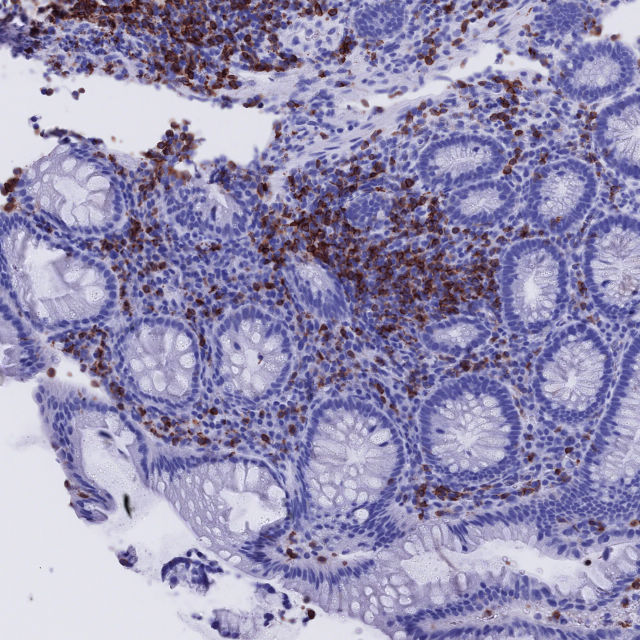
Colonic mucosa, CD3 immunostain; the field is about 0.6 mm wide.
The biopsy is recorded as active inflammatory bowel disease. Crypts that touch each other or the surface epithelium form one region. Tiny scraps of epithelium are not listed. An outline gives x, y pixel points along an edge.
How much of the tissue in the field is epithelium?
About 45%.
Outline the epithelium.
406,9 397,1 377,3 360,12 352,25 361,38 377,42 400,31 406,20
586,14 575,3 561,3 549,10 544,17 543,25 551,34 565,35 578,28 585,20
631,49 618,40 586,43 560,63 557,85 571,99 587,102 624,89 636,75
639,94 607,106 594,126 595,140 606,161 634,179 639,179
14,169 17,206 0,210 0,382 37,381 32,398 79,518 98,525 117,506 88,470 91,436 202,542 163,566 170,587 205,594 223,563 253,579 263,603 275,582 389,639 639,639 621,626 519,615 454,623 511,608 593,613 639,582 639,528 628,523 639,502 639,334 576,478 458,521 408,515 393,505 406,462 399,433 353,397 312,413 290,486 257,458 158,448 122,409 56,378 40,335 106,320 118,292 104,263 37,225 106,233 122,219 122,191 110,166 68,135; excluding 410,563 414,561 427,559 430,561 441,563 444,565 445,568 439,571 436,575 431,576 421,581 413,573 410,567; excluding 476,555 480,548 488,542 520,542 535,549 544,557 554,560 577,561 584,568 577,573 574,580 562,577 549,583 503,563 485,563 481,566; excluding 352,536 352,557 347,560 301,563 283,560 275,554 276,547 287,533 304,523 327,521; excluding 226,494 230,492 240,495 253,495 259,500 261,506 265,510 271,511 278,517 256,528 246,522 241,529 235,530 232,525 234,507 227,499; excluding 31,247 34,249 43,247 51,252 61,252 48,262 53,273 51,293 49,295 40,295 36,290 31,275 31,267 26,262 28,250
164,185 167,210 183,227 225,238 246,230 254,201 239,182 221,175 204,180 177,174 172,184
295,256 289,265 289,274 302,301 321,318 341,319 347,310 347,285 332,258
390,201 381,195 361,198 352,203 346,212 356,228 364,231 379,229 389,220 393,212
432,143 422,154 418,170 427,184 450,191 446,204 450,218 469,229 490,227 506,218 515,196 506,183 495,178 505,160 501,146 490,137 475,134 452,135
546,240 517,243 502,258 504,317 511,330 523,335 534,335 549,327 563,312 568,297 566,260
578,160 569,159 544,166 531,179 526,197 526,214 540,228 553,233 565,232 583,217 596,193 596,180 590,168
613,215 590,230 583,272 599,310 622,319 639,310 639,221
138,318 120,332 113,347 121,380 146,401 172,410 186,409 200,390 200,349 194,334 176,319
247,307 229,315 214,332 211,381 237,403 255,406 286,382 293,350 280,322
477,372 443,385 419,413 425,457 450,480 487,480 517,458 519,414 507,390
488,331 478,317 454,316 427,326 422,340 434,352 459,356 482,345
580,324 563,329 538,359 533,379 536,399 545,412 565,424 579,423 599,408 613,371 613,359 596,332
276,615 263,606 251,612 219,608 212,613 209,622 225,639 255,639 264,627 276,619